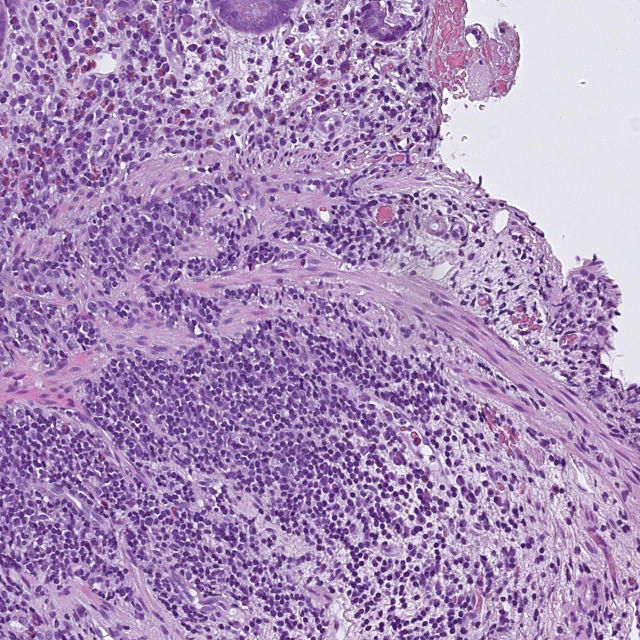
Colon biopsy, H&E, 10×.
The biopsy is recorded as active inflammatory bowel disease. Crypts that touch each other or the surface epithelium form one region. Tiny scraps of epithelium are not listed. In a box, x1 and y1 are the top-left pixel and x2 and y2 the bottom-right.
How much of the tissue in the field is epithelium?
Under 5%.
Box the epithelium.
x1=209 y1=0 x2=303 y2=35
x1=358 y1=0 x2=422 y2=43